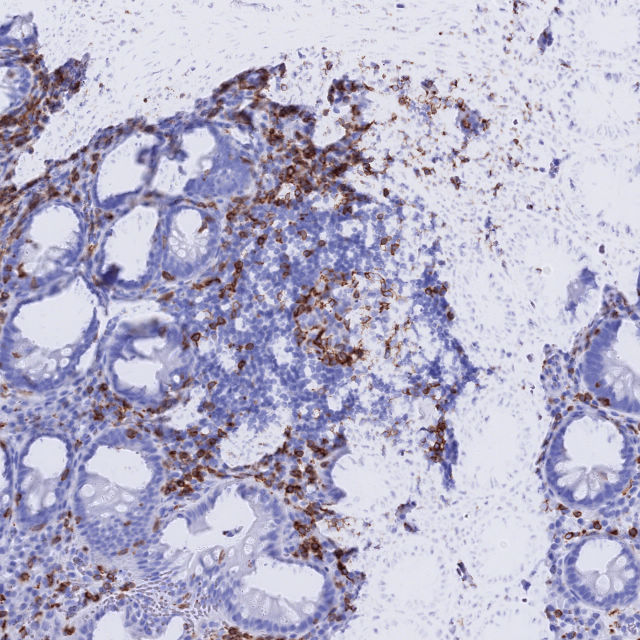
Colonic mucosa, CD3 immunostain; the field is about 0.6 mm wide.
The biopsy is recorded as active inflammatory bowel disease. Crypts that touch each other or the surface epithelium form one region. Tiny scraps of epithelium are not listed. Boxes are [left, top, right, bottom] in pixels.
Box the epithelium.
[0, 12, 39, 117]
[89, 118, 256, 291]
[0, 199, 101, 395]
[107, 318, 195, 413]
[582, 319, 639, 418]
[0, 426, 337, 639]
[321, 448, 351, 503]
[544, 410, 637, 510]
[564, 530, 639, 611]
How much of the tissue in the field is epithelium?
About 30%.